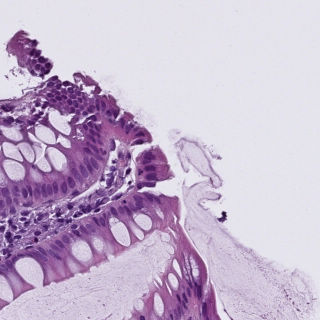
Colon biopsy, H&E, 10×.
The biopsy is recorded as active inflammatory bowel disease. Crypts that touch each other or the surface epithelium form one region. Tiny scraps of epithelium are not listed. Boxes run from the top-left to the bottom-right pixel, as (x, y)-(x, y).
Epithelium:
(0, 70)-(222, 319)
(10, 33)-(53, 78)
Epithelium makes up about 50% of the tissue, in 2 regions, 1 cut by the border.